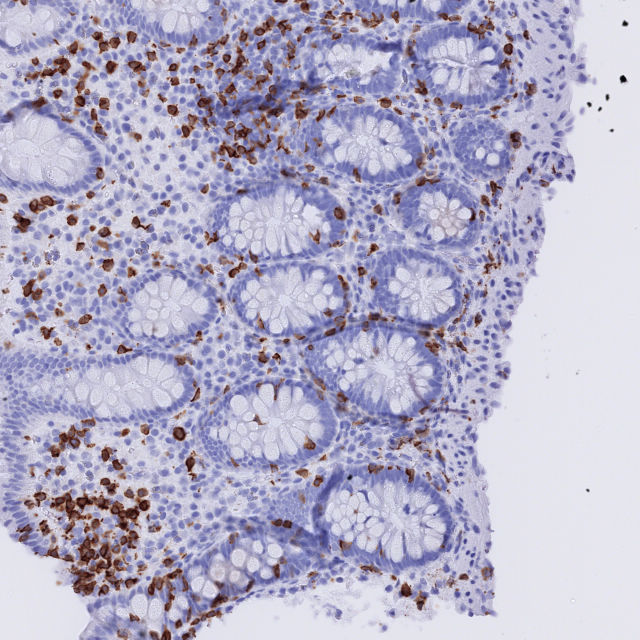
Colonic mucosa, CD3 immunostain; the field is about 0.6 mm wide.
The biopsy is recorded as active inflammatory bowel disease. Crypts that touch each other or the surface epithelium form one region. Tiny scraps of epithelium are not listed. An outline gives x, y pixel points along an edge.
Epithelium:
(41, 99) (9, 108) (0, 100) (0, 270) (7, 248) (7, 209) (14, 198) (72, 198) (105, 176) (104, 154) (95, 141)
(0, 64) (6, 59) (32, 57) (61, 46) (71, 37) (79, 21) (80, 3) (77, 0) (0, 0)
(106, 0) (118, 27) (161, 46) (197, 49) (214, 43) (230, 21) (222, 0)
(301, 131) (297, 148) (315, 166) (370, 185) (412, 178) (425, 161) (414, 126) (373, 104) (333, 106)
(303, 57) (306, 82) (316, 92) (391, 95) (401, 84) (404, 57) (419, 90) (440, 107) (492, 106) (511, 86) (511, 62) (490, 33) (448, 22) (474, 0) (347, 0) (373, 23) (421, 21) (433, 26) (405, 46) (365, 33) (335, 32) (311, 42)
(466, 122) (452, 141) (454, 157) (462, 168) (481, 180) (507, 174) (515, 162) (515, 143) (509, 129) (491, 118)
(456, 268) (417, 247) (387, 249) (368, 280) (386, 317) (348, 324) (350, 287) (316, 261) (347, 233) (337, 197) (279, 174) (226, 196) (206, 219) (212, 246) (255, 265) (232, 285) (233, 312) (263, 337) (307, 342) (302, 357) (311, 380) (266, 377) (229, 391) (198, 422) (204, 459) (228, 472) (263, 474) (316, 461) (338, 434) (327, 393) (391, 423) (429, 411) (445, 392) (446, 368) (422, 333) (462, 311) (464, 280)
(397, 199) (396, 219) (419, 242) (443, 251) (463, 252) (474, 247) (481, 236) (479, 205) (455, 182) (419, 181)
(210, 282) (172, 264) (119, 287) (109, 302) (116, 329) (129, 341) (119, 353) (71, 355) (22, 344) (8, 335) (0, 310) (0, 524) (14, 543) (40, 559) (59, 556) (30, 494) (32, 444) (44, 423) (139, 427) (174, 416) (198, 392) (195, 371) (172, 349) (200, 339) (217, 320) (220, 296)
(457, 523) (438, 488) (409, 466) (340, 467) (320, 487) (282, 494) (262, 520) (168, 576) (96, 598) (78, 639) (172, 639) (335, 554) (375, 574) (421, 570) (450, 552)
Epithelium makes up about 45% of the tissue, in 10 regions, 6 cut by the border.